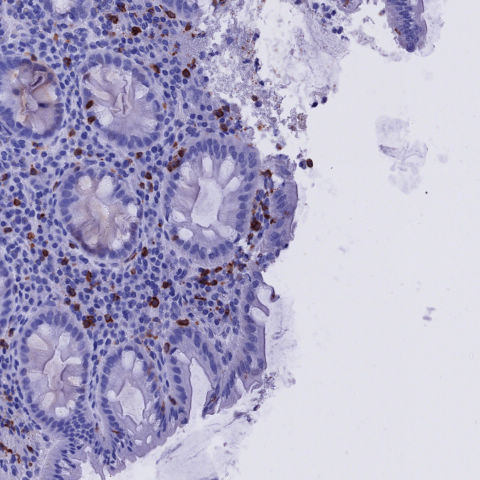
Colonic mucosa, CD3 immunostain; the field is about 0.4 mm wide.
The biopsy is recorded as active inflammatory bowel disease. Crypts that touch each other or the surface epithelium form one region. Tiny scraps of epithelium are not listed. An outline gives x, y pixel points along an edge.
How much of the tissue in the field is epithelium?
About 40%.
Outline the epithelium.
1,58 1,120 25,138 52,137 64,118 59,82 46,66 29,58
36,0 59,21 77,21 84,17 91,0
90,56 80,71 83,110 90,123 123,149 152,145 165,127 154,85 126,58 108,52
157,0 177,14 188,19 201,16 213,2 213,0
383,0 388,23 402,50 413,53 423,48 428,34 425,1
0,254 0,336 8,325 16,292 12,274
285,157 274,161 268,177 272,219 242,304 239,346 226,369 197,328 177,327 165,346 173,387 168,402 154,364 140,348 124,345 100,372 100,427 89,407 91,352 85,334 69,314 56,309 31,321 20,339 19,378 32,414 54,443 41,479 82,479 86,467 99,477 118,474 188,421 196,379 203,378 207,386 204,416 233,409 267,367 272,307 279,299 264,274 288,248 296,228 297,185
83,167 73,172 60,189 60,217 87,254 103,260 122,260 138,242 143,207 114,172
252,144 209,137 173,159 163,212 172,242 191,263 218,264 235,255 266,172